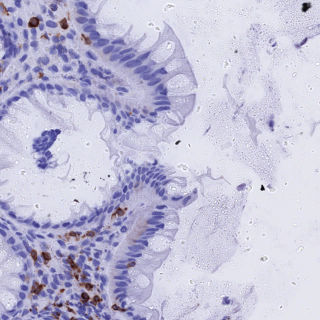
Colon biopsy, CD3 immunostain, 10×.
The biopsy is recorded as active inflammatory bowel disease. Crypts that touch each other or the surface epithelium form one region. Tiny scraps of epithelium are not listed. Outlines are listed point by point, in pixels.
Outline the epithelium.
0,9 0,76 12,62 17,52 17,47 1,18
70,0 85,44 124,79 127,95 118,97 60,82 30,84 0,108 0,146 14,147 9,141 13,132 5,121 15,122 17,115 31,106 48,124 30,141 35,167 47,174 65,165 70,155 67,153 59,163 51,149 61,134 78,130 67,109 76,102 85,107 89,120 95,113 103,119 99,138 113,161 110,169 115,182 107,181 100,188 99,203 83,201 72,207 66,218 54,221 51,214 38,216 30,204 15,204 15,196 4,188 8,181 0,178 0,212 39,232 82,230 122,212 134,212 134,222 109,269 112,305 124,319 162,319 161,311 151,303 156,289 154,275 173,253 183,212 205,198 206,183 213,176 209,170 189,180 178,174 172,165 161,161 158,145 169,142 194,111 198,88 194,67 169,24 145,45 146,32 139,36 132,33 132,25 125,29 103,19 101,12 107,0
0,225 0,254 4,255 0,261 0,319 12,319 19,315 30,293 31,251
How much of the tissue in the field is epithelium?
About 50%.